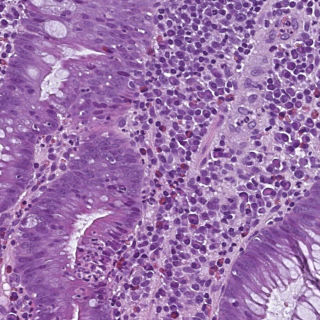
Colon biopsy, H&E, 10×.
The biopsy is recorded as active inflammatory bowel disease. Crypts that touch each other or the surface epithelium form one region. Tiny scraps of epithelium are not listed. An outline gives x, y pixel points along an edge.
Epithelium:
(23, 0) (0, 89) (0, 213) (23, 193) (41, 139) (68, 123) (82, 143) (21, 222) (13, 271) (31, 319) (112, 319) (107, 263) (141, 217) (145, 177) (115, 125) (153, 43) (156, 0)
(319, 179) (286, 217) (249, 239) (219, 297) (216, 319) (266, 319) (273, 293) (299, 281) (290, 319) (319, 319)
Epithelium makes up about 45% of the tissue, in 2 regions, 2 cut by the border.